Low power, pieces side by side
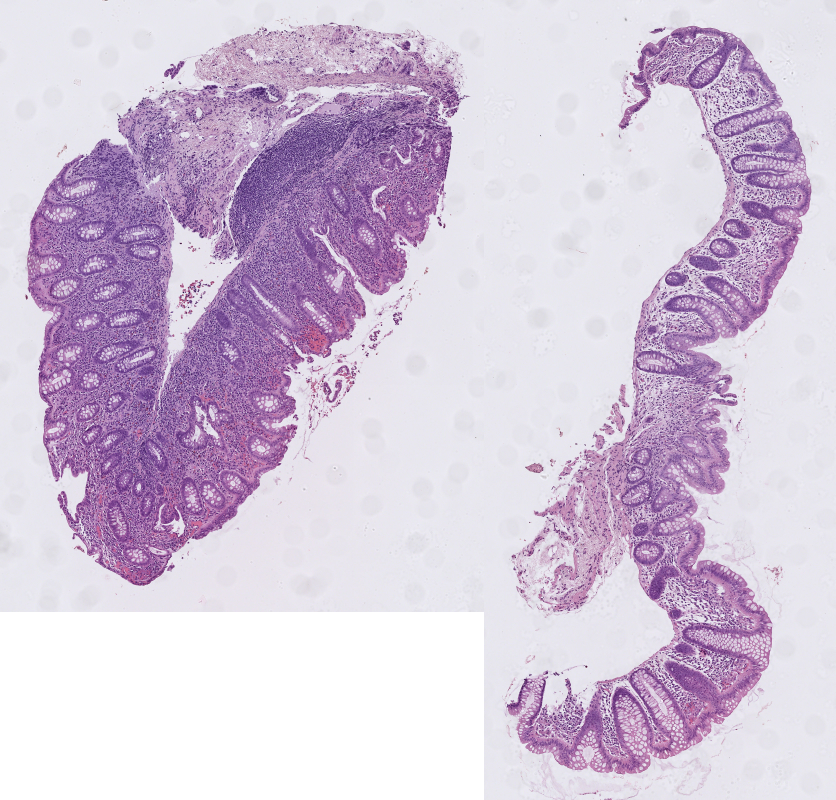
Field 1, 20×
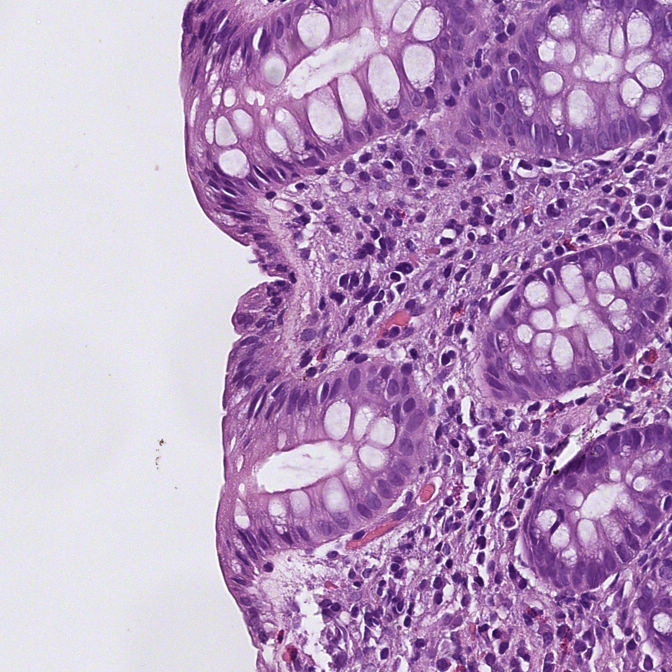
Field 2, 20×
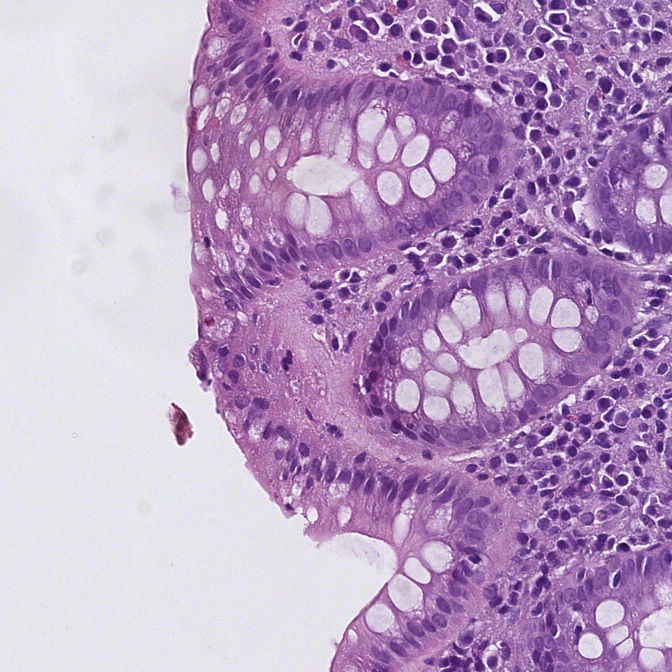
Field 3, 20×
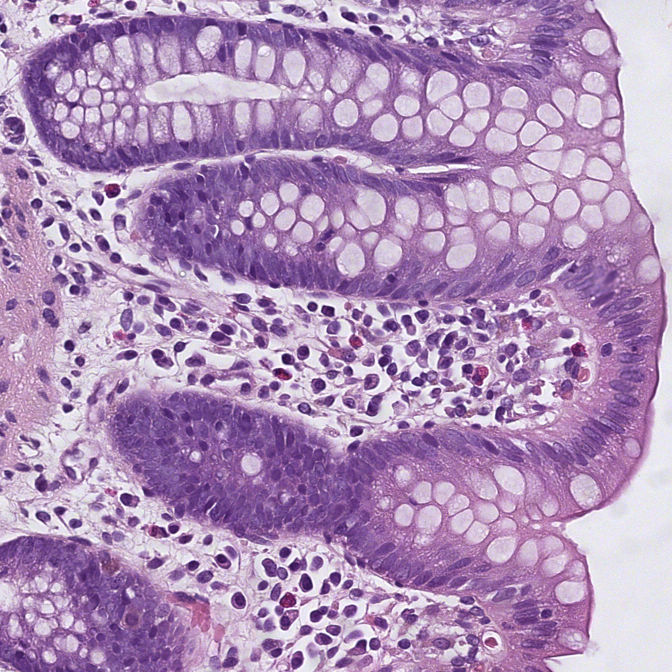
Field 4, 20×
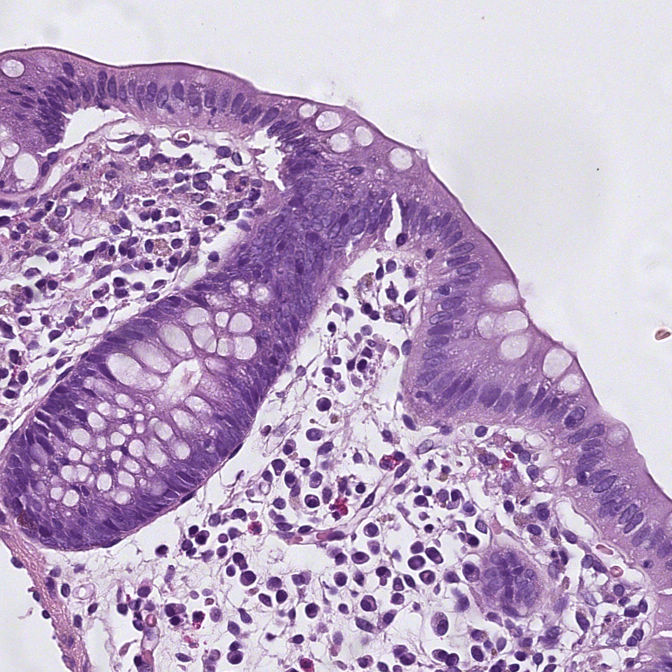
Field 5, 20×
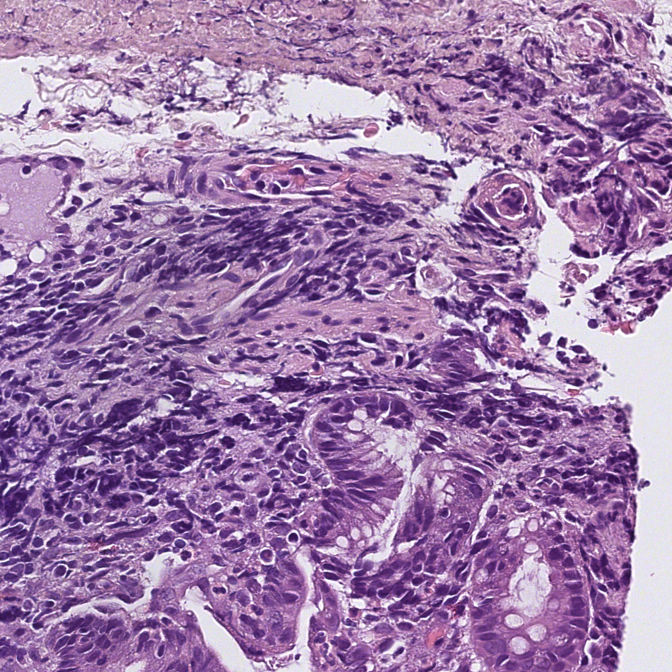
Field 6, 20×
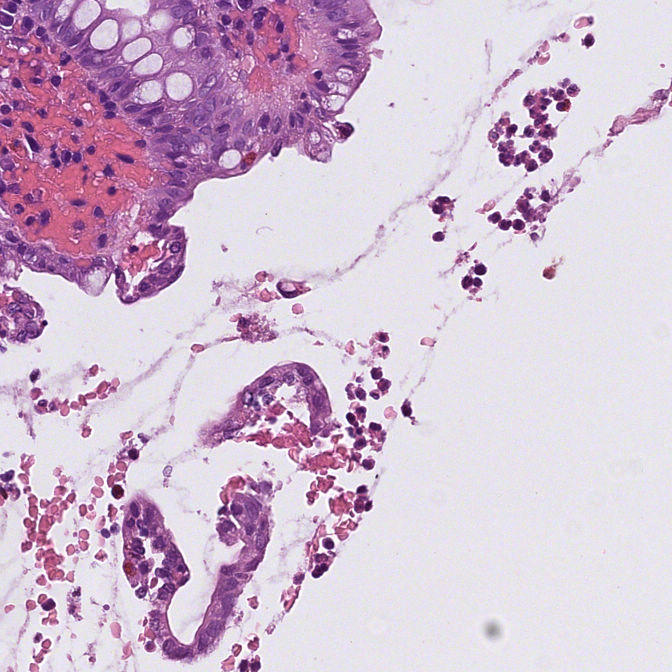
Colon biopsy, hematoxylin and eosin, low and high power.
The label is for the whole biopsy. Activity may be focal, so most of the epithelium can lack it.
Inflammatory bowel disease, active.